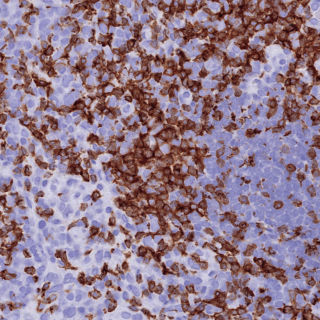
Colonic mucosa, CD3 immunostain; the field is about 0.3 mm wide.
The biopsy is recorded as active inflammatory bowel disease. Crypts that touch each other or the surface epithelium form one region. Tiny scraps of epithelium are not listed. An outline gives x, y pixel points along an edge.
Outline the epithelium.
There is no epithelium in this field.